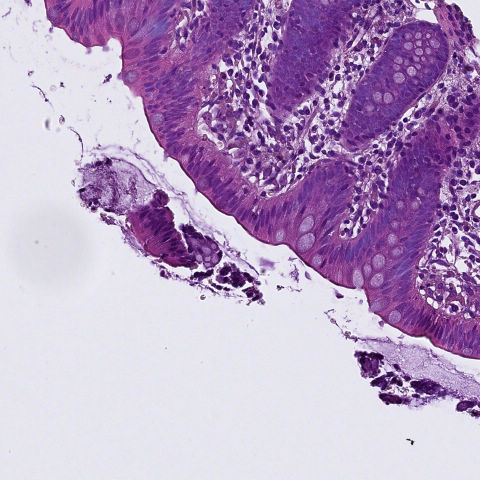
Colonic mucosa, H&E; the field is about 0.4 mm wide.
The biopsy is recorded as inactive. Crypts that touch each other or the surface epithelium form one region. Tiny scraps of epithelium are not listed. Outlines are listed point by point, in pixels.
Epithelium:
43,0 50,22 90,48 105,47 111,39 120,44 121,78 141,99 157,142 219,211 259,241 287,246 330,282 362,291 385,323 479,360 479,321 436,308 418,285 452,159 452,141 440,125 430,122 402,153 382,209 366,229 343,237 341,225 354,190 345,164 329,161 295,188 268,198 199,130 210,68 247,25 257,0 208,0 198,28 179,50 174,42 183,0
365,0 292,1 268,85 272,107 287,113 313,95 352,14
439,25 415,20 393,33 352,96 341,128 347,146 357,149 384,134 443,75 451,46
479,100 465,113 463,118 462,129 469,135 476,134 479,130
127,217 138,240 149,253 164,263 193,270 198,267 210,269 219,260 220,250 214,239 186,224 176,228 174,215 168,206 168,196 161,190 154,192 149,203 139,205
Epithelium makes up about 50% of the tissue, in 5 regions, 3 cut by the border.